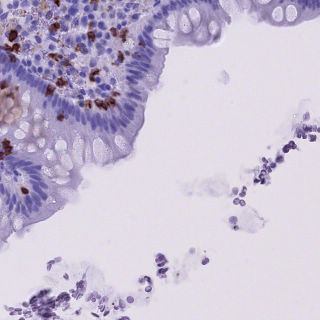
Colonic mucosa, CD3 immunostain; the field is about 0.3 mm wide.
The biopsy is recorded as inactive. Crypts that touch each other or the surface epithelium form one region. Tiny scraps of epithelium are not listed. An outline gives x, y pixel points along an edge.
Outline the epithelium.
319,0 168,0 130,36 119,92 102,110 72,103 0,44 0,158 23,180 13,187 0,177 0,241 69,204 84,167 132,153 172,47 218,40 233,8 290,27 319,17
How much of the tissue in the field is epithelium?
About 45%.